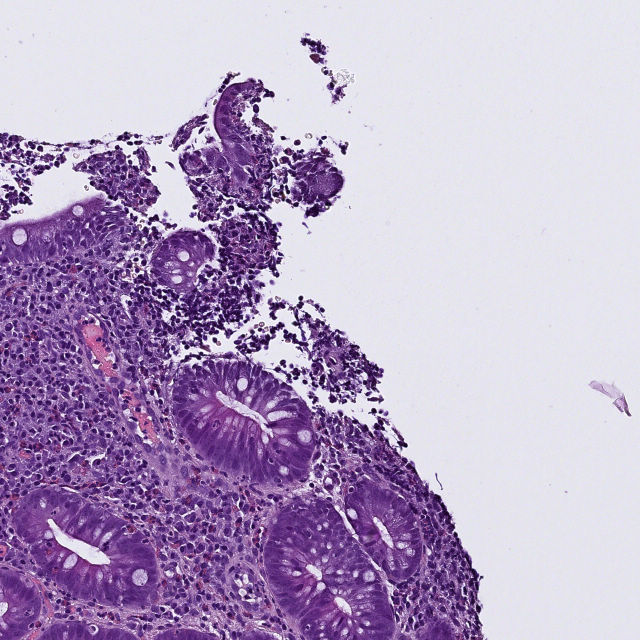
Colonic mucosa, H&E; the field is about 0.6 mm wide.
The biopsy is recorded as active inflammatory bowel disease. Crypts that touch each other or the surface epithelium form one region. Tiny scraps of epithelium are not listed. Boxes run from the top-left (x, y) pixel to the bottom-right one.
Epithelium:
(178, 80) to (259, 184)
(0, 197) to (128, 264)
(151, 230) to (216, 298)
(295, 159) to (344, 204)
(171, 360) to (319, 488)
(12, 488) to (160, 610)
(264, 481) to (424, 639)
(0, 568) to (42, 639)
(38, 622) to (138, 639)
(158, 629) to (218, 639)
(420, 622) to (457, 639)
Epithelium makes up about 30% of the tissue, in 11 regions, 6 cut by the border.